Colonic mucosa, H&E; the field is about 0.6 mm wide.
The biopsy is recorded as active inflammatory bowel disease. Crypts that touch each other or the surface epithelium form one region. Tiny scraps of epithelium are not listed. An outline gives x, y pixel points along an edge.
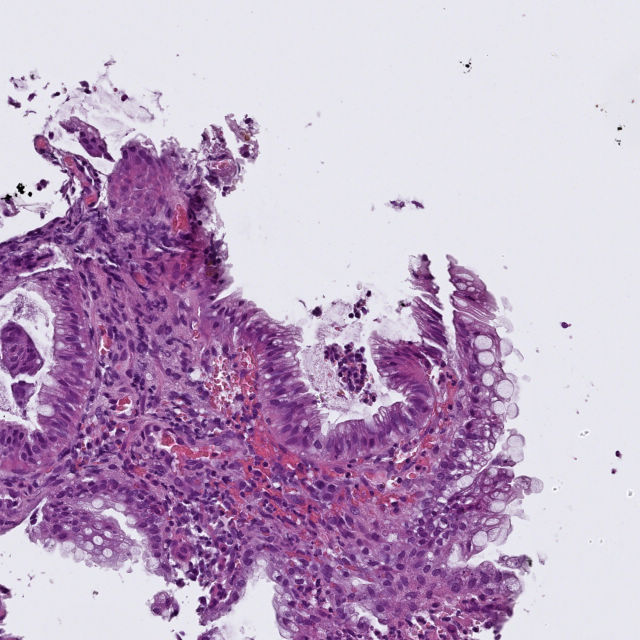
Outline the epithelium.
60,123 67,133 78,136 78,142 90,156 106,159 110,157 107,144 97,128 77,117
130,141 120,150 109,178 109,193 134,212 150,216 164,213 175,192 173,183 180,163 172,150 159,152
194,183 188,212 201,334 249,356 248,380 265,417 268,443 288,460 319,467 411,439 434,411 437,391 428,372 434,366 446,368 447,357 456,361 466,382 459,387 454,423 422,481 407,533 377,548 374,557 402,574 416,575 442,597 475,596 512,610 521,594 518,577 489,562 469,563 486,547 479,538 501,536 510,519 508,507 519,494 511,459 492,454 505,426 497,405 505,402 499,387 507,376 502,338 492,325 497,304 486,285 450,262 455,334 449,335 431,260 422,253 409,271 413,286 423,293 412,310 419,338 370,338 379,376 404,399 368,418 327,423 304,382 299,334 235,292 220,296 233,280 229,254 217,237 222,220 212,191 202,181
68,268 0,271 0,301 17,290 32,291 54,315 53,364 48,380 41,385 25,379 36,376 44,363 32,337 13,323 0,333 0,367 12,380 12,394 20,408 26,409 36,398 37,424 32,429 0,418 0,470 20,476 46,472 79,424 101,340 84,312 81,281
47,494 38,524 41,541 71,544 104,566 125,561 138,544 154,575 164,580 172,575 165,516 147,484 110,474 94,481 65,481
159,591 152,597 147,605 149,611 155,617 160,617 167,621 171,620 179,612 180,604 171,592
243,541 237,551 235,572 216,606 198,615 201,621 212,625 196,639 228,639 224,631 213,622 232,610 244,597 248,583 257,572 262,572 275,584 273,606 278,626 286,634 285,639 314,639 319,630 331,621 319,600 314,582 291,550 261,538
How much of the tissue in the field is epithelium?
About 40%.